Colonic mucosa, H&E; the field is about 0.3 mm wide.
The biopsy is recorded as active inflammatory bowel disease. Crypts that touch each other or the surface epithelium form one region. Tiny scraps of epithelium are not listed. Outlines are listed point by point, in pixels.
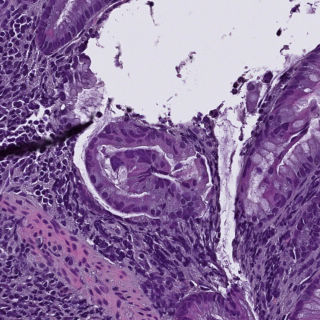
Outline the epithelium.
37,48 47,55 56,52 109,5 121,0 47,0 33,25
83,53 66,60 57,69 53,78 55,121 61,128 69,131 79,126 81,117 77,113 77,103 81,96 98,83 91,68 90,58
90,139 85,170 97,193 115,210 183,220 208,207 213,184 205,158 174,135 123,117
319,45 300,61 254,134 234,198 249,226 269,223 319,166
251,81 247,85 245,108 250,114 255,114 260,101 262,85 259,82
319,191 290,236 288,258 294,264 304,262 319,246
255,318 242,288 236,283 229,285 224,293 203,291 191,294 178,305 175,319
319,274 309,282 286,319 319,319
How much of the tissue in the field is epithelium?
About 35%.